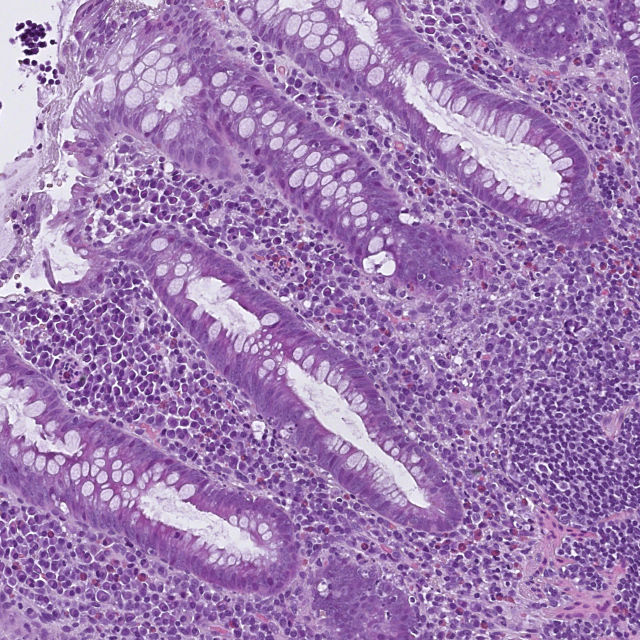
Colon biopsy, H&E, 10×.
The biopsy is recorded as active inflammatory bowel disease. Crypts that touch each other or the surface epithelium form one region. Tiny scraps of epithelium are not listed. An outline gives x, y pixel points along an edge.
Epithelium:
(81, 5) (56, 65) (68, 79) (90, 77) (95, 84) (72, 110) (74, 139) (64, 147) (79, 174) (66, 207) (54, 214) (43, 193) (23, 194) (7, 207) (4, 220) (12, 223) (15, 244) (0, 263) (0, 288) (31, 266) (43, 219) (88, 264) (80, 279) (56, 281) (50, 254) (42, 251) (44, 275) (65, 297) (101, 290) (118, 260) (137, 263) (216, 369) (281, 438) (395, 523) (429, 533) (452, 530) (463, 515) (455, 489) (392, 419) (354, 358) (234, 262) (182, 231) (138, 231) (105, 247) (92, 237) (91, 210) (108, 150) (131, 135) (185, 169) (220, 178) (229, 174) (231, 146) (258, 159) (283, 195) (322, 225) (361, 271) (418, 295) (460, 283) (460, 242) (426, 225) (365, 155) (228, 50) (205, 8) (225, 0); excluding (288, 363) (292, 362) (316, 381) (331, 387) (347, 403) (349, 408) (362, 421) (371, 439) (385, 454) (401, 464) (410, 474) (428, 504) (427, 506) (423, 507) (413, 503) (407, 494) (392, 480) (391, 476) (373, 462) (362, 450) (327, 429) (321, 423) (314, 411) (296, 392) (288, 376); excluding (189, 288) (200, 280) (208, 281) (211, 278) (219, 280) (222, 283) (221, 286) (228, 291) (228, 297) (256, 318) (259, 323) (258, 328) (251, 333) (244, 329) (237, 331) (229, 329) (203, 305) (190, 297); excluding (178, 86) (180, 88) (180, 94) (182, 96) (182, 104) (179, 107) (174, 107) (170, 112) (164, 109) (159, 109) (159, 97) (163, 95) (166, 91) (172, 89) (174, 86)
(229, 0) (254, 36) (335, 92) (392, 114) (488, 206) (570, 246) (607, 237) (612, 224) (588, 190) (582, 148) (539, 110) (467, 80) (410, 28) (396, 0) (352, 0) (376, 21) (372, 46) (340, 15) (343, 0) (306, 0) (303, 11); excluding (405, 78) (409, 76) (423, 84) (440, 106) (469, 120) (476, 128) (508, 142) (518, 141) (536, 148) (554, 165) (561, 178) (558, 193) (542, 200) (518, 193) (504, 180) (499, 180) (493, 170) (458, 141) (454, 142) (450, 134) (441, 131) (407, 100)
(475, 0) (501, 39) (535, 58) (563, 56) (581, 22) (576, 0)
(609, 0) (606, 5) (608, 23) (628, 67) (630, 113) (639, 134) (639, 174) (639, 0)
(0, 331) (0, 388) (22, 394) (26, 410) (38, 409) (32, 419) (43, 439) (63, 446) (76, 440) (72, 454) (43, 450) (15, 433) (0, 403) (1, 485) (32, 505) (123, 535) (170, 565) (231, 591) (271, 596) (294, 579) (301, 548) (283, 509) (225, 488) (101, 419) (70, 411); excluding (141, 497) (148, 496) (152, 490) (162, 485) (166, 490) (179, 495) (184, 502) (204, 513) (221, 518) (247, 534) (261, 552) (246, 558) (242, 554) (210, 543) (191, 531) (176, 528) (146, 513)
(327, 560) (313, 587) (311, 612) (327, 639) (423, 639) (421, 618) (403, 591) (363, 564) (338, 556)
Epithelium makes up about 40% of the tissue, in 6 regions, 6 cut by the border.